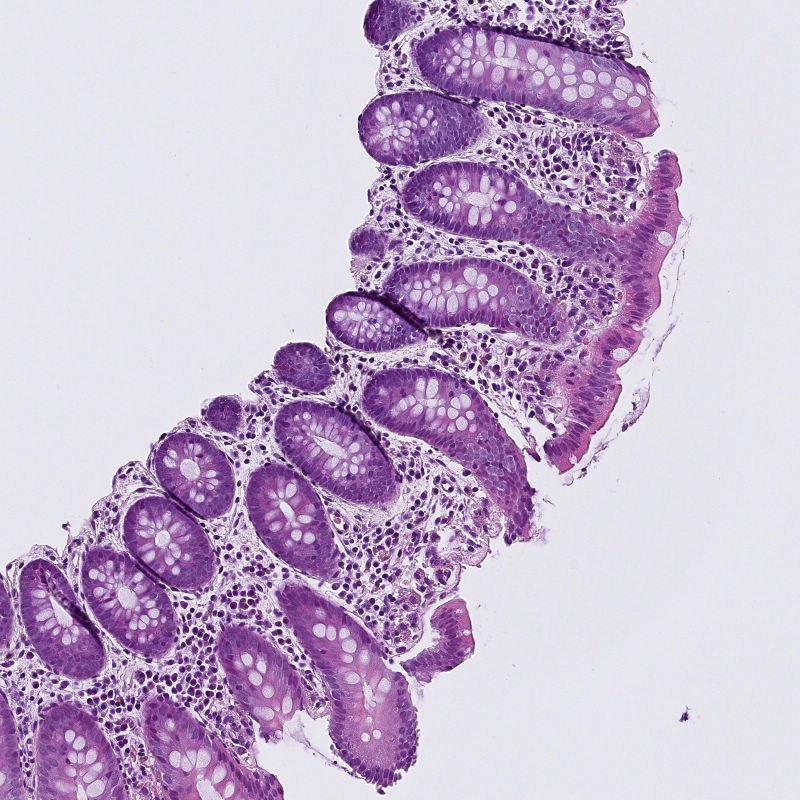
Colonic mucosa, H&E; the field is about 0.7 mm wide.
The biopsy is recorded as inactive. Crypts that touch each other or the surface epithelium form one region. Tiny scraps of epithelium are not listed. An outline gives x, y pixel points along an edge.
Epithelium:
358,121 366,152 392,167 450,156 486,136 483,115 457,96 542,109 632,140 651,137 659,125 648,74 623,55 486,22 447,28 414,53 421,75 449,97 428,90 382,96
364,32 371,43 381,45 396,39 414,26 418,14 405,1 376,0 368,7 364,18
352,237 352,251 357,255 365,257 379,255 388,243 386,236 374,229 363,229
666,149 655,158 646,202 626,226 546,201 514,174 482,162 430,166 402,192 410,214 451,234 528,243 584,262 612,255 618,262 621,311 594,342 588,362 565,383 563,431 543,446 548,464 562,474 583,458 591,438 609,419 622,391 617,369 637,352 662,298 659,274 682,220 677,193 681,169
282,348 276,355 274,368 283,382 312,393 328,387 332,380 332,369 318,347 299,342
571,324 562,308 524,275 478,257 404,265 378,290 341,294 326,310 334,336 368,354 416,344 427,328 477,324 553,345 563,341
376,374 362,394 367,414 381,427 418,438 470,469 505,516 505,541 525,538 535,512 525,456 480,394 460,377 430,367
193,433 171,435 156,452 155,472 167,496 143,498 129,509 123,525 129,552 98,547 81,568 95,617 118,642 150,658 166,654 176,637 177,616 164,586 193,589 215,572 197,518 223,515 236,491 225,454
222,396 209,406 206,418 210,425 219,432 232,433 239,428 243,419 243,411 241,405 230,396
261,467 252,475 246,491 249,517 257,533 288,564 314,576 327,577 336,567 338,555 319,496 291,469 279,464
279,412 275,421 279,448 322,488 371,509 397,497 399,488 391,461 376,437 354,415 310,400 292,402
0,576 0,649 10,641 14,630 11,600
31,562 21,573 19,589 21,613 37,653 64,676 94,677 107,660 97,628 62,572 44,559
231,626 219,635 217,644 230,690 242,712 257,724 261,737 276,742 285,723 306,706 303,687 281,652 247,628
286,585 278,603 326,684 337,754 367,783 392,786 417,756 408,678 425,683 465,660 475,643 466,604 454,599 440,606 431,619 433,644 395,671 377,641 342,607 305,585
0,694 0,799 26,799 17,729
53,709 41,722 36,744 38,799 79,799 80,791 86,799 129,799 117,759 93,718 66,703
145,706 144,738 166,799 203,799 200,783 222,799 285,799 275,775 240,765 187,711 160,697
Epithelium makes up about 55% of the tissue, in 18 regions, 5 cut by the border.